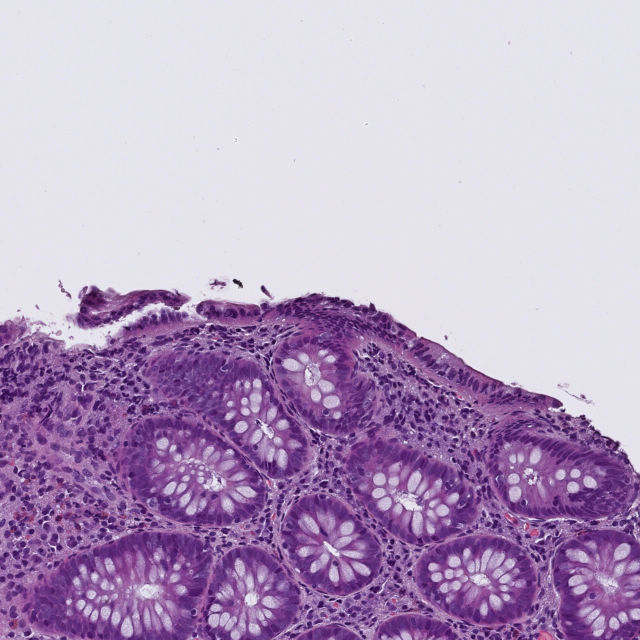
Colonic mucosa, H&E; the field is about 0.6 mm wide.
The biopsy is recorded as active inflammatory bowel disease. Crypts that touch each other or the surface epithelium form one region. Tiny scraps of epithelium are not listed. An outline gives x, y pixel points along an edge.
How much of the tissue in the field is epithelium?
About 60%.
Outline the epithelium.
24,318 22,317 14,320 9,319 0,324 0,348 5,344 22,340 24,338 28,328
76,321 82,328 98,328 137,312 138,317 124,325 122,332 129,336 150,335 184,326 189,316 180,308 189,299 177,291 144,290 122,295 111,288 103,291 93,286 80,303
154,355 144,370 150,382 206,415 231,442 180,417 147,419 126,435 118,460 130,490 159,515 188,525 231,526 257,515 267,497 260,471 287,478 312,456 273,382 256,363 224,353
196,307 206,320 228,325 288,320 305,326 279,346 274,370 295,410 317,429 342,436 365,428 373,419 378,395 374,383 360,371 356,352 365,343 378,342 501,419 488,444 485,465 502,502 512,512 540,520 593,520 627,506 634,486 629,467 601,452 536,433 549,425 531,411 562,405 557,399 474,369 386,313 355,316 329,311 316,296 260,304 210,299
297,502 287,515 281,536 303,580 335,596 368,585 378,575 382,561 372,532 332,497 313,495
351,453 347,483 397,538 423,545 458,534 474,522 476,497 450,465 388,440 364,441
23,606 39,631 74,639 188,639 199,622 209,639 272,639 294,622 301,596 260,548 231,551 212,574 203,542 144,531 73,556
298,639 361,639 348,629 338,625 318,627
373,638 459,639 456,633 445,623 421,615 401,615 388,620 378,628
418,563 417,585 426,600 451,616 479,625 499,625 523,617 538,589 536,571 521,548 490,535 441,545
614,529 589,530 558,549 552,572 567,639 632,639 637,635 639,543